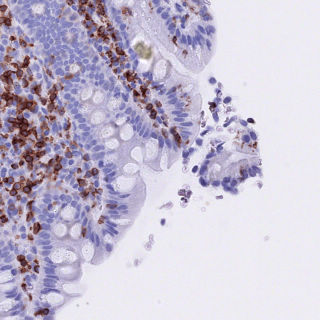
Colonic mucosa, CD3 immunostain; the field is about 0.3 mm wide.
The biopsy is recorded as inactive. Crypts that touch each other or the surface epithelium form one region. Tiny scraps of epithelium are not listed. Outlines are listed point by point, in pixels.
Epithelium:
205,7 195,22 185,25 167,0 104,0 133,67 166,106 169,125 161,129 101,63 63,0 8,0 38,43 105,183 98,219 61,185 47,185 33,208 41,262 38,310 44,319 55,319 75,296 64,286 79,281 82,265 109,256 145,201 141,167 159,172 162,158 171,165 195,139 203,123 195,81 180,74 165,54 189,70 205,66 216,34 214,18
248,125 242,127 236,133 230,150 224,146 226,140 218,141 199,167 198,180 202,186 220,188 226,193 234,194 249,178 261,175 258,133
0,223 0,319 35,319 28,311 14,246
Epithelium makes up about 55% of the tissue, in 3 regions, 2 cut by the border.